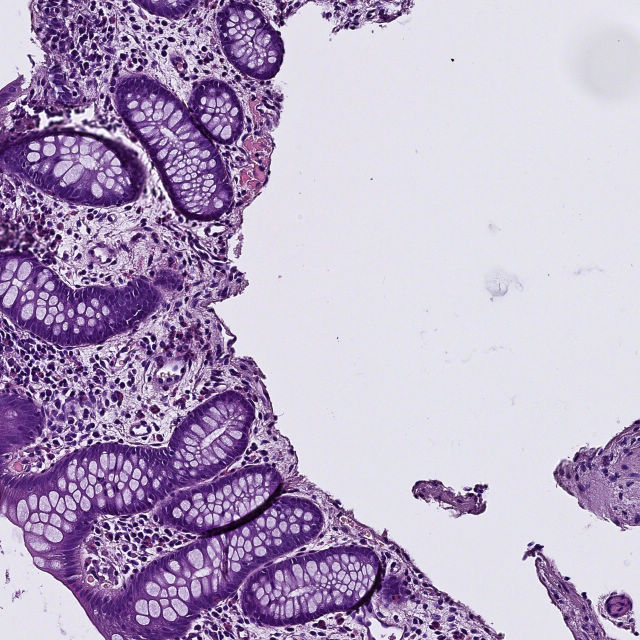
Colon biopsy, H&E, 10×.
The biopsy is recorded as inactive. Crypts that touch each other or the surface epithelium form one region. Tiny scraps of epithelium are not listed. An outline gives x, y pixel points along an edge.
Epithelium:
0,91 0,173 16,175 46,194 79,206 116,208 139,198 147,174 129,148 73,127 15,136 8,128 10,106 22,93 23,77
122,79 116,110 151,159 176,210 202,223 228,213 235,193 222,148 239,139 246,121 236,92 219,79 205,79 185,103 143,74
132,0 152,14 173,20 188,13 199,0
230,2 216,19 226,58 245,76 259,81 273,78 286,52 281,36 260,9 246,1
0,251 0,310 60,347 99,345 133,329 184,284 179,273 161,270 124,286 74,289 28,249
409,590 369,547 334,546 274,564 314,540 325,520 313,502 286,495 270,465 198,485 249,443 256,411 240,393 225,391 190,412 165,447 102,442 43,473 17,474 12,457 42,434 46,419 30,397 0,391 0,513 22,531 35,566 73,595 105,639 179,639 244,580 244,612 270,628 401,606; excluding 201,536 154,560 119,588 94,584 84,568 83,543 100,517 128,517 157,507 161,524
Epithelium makes up about 45% of the tissue, in 6 regions, 5 cut by the border.